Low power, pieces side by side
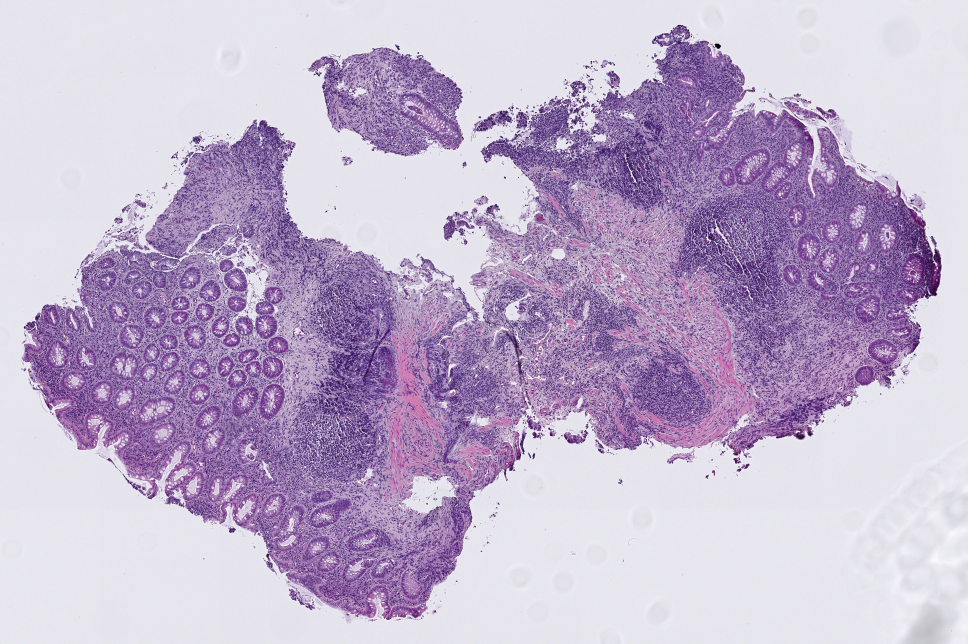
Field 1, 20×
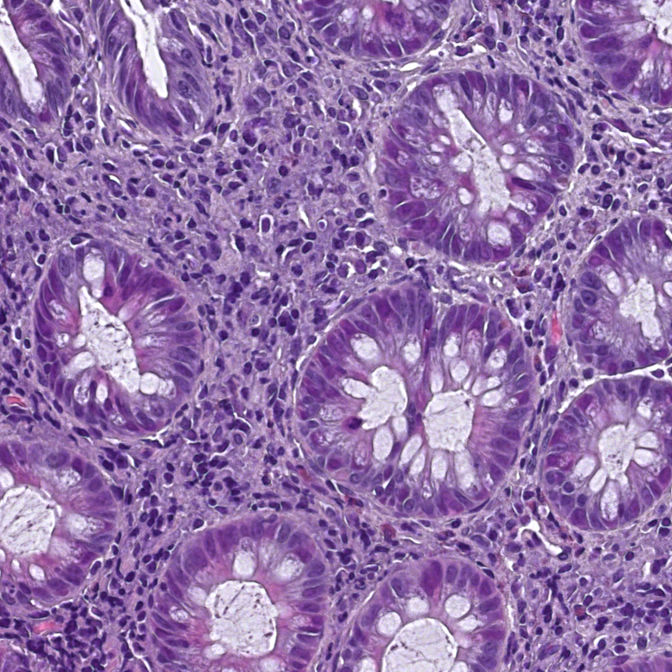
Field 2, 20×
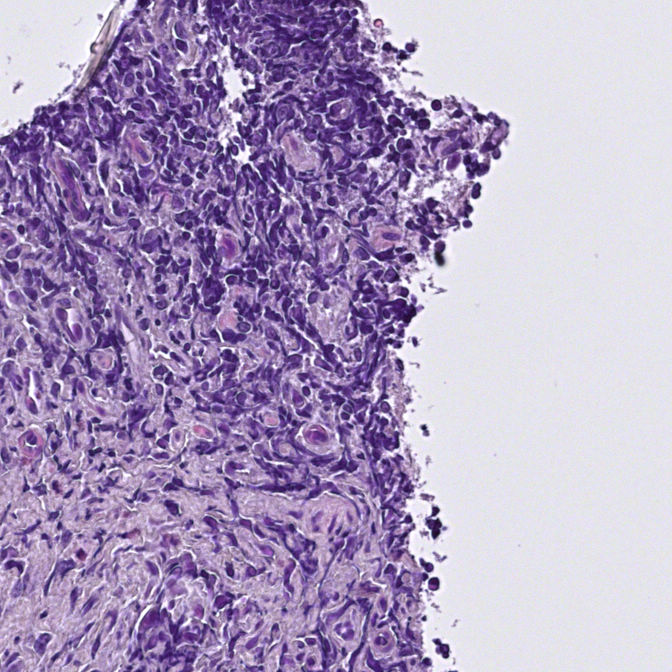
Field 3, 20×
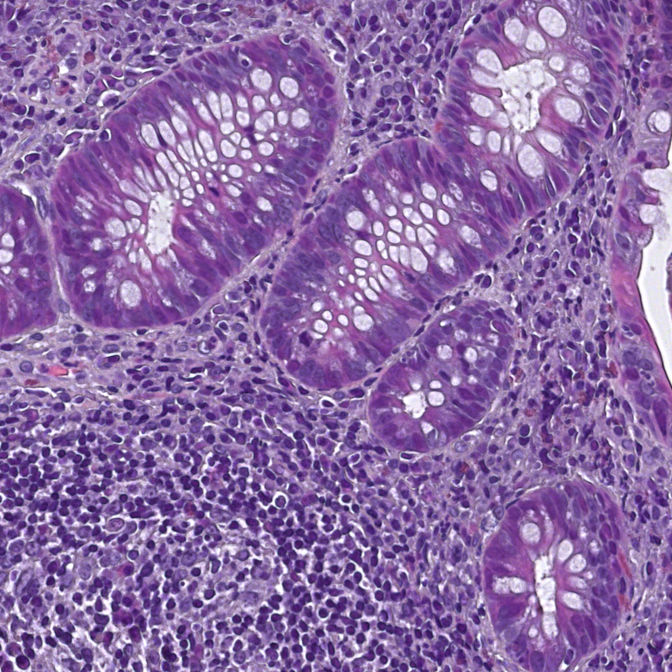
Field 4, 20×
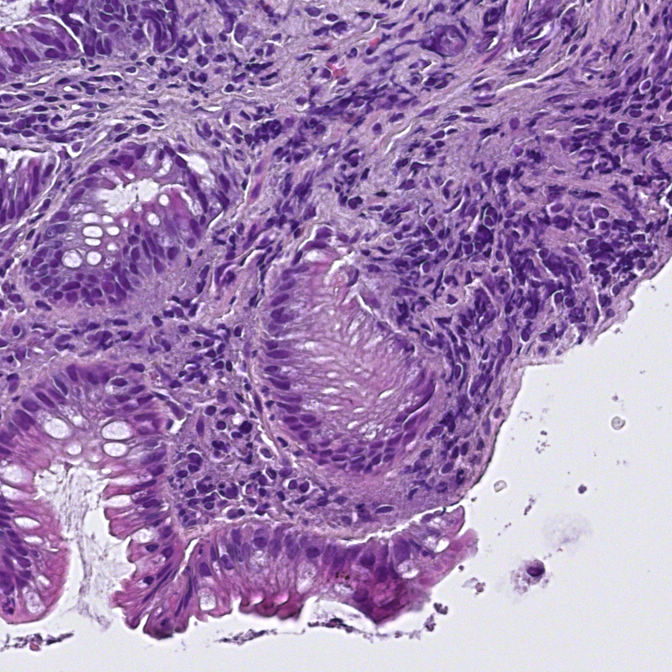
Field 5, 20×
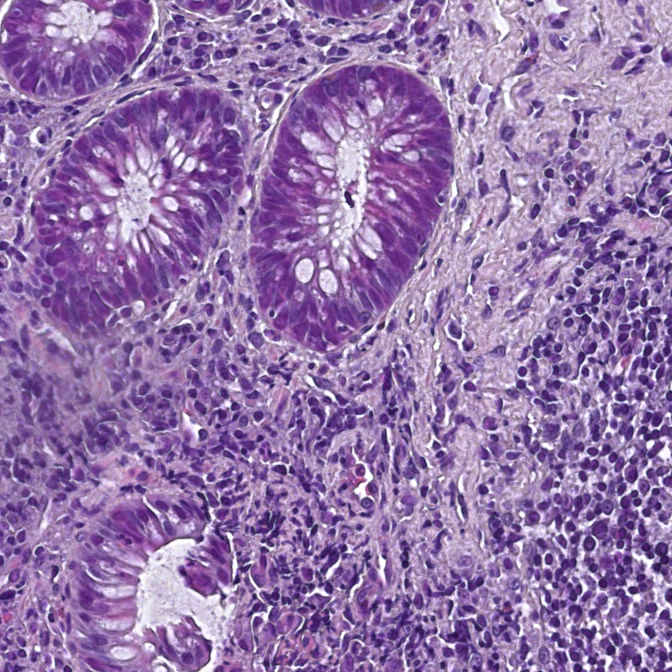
Endoscopic colon biopsy, H&E.
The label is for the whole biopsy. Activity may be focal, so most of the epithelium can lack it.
Active colitis: neutrophils are present within the epithelium.